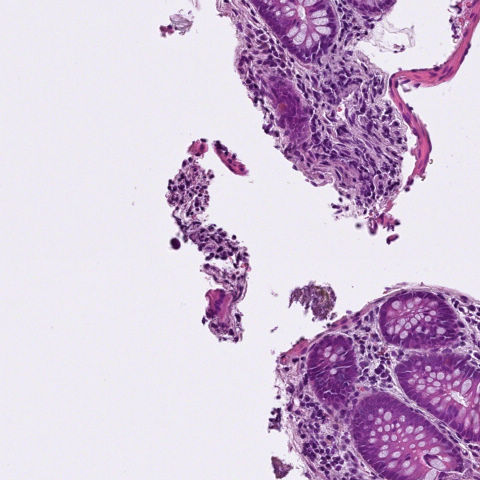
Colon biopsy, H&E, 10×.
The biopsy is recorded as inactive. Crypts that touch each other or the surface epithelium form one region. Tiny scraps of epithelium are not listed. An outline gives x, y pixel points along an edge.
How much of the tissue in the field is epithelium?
About 30%.
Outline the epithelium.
249,0 284,47 300,61 316,63 334,43 339,25 329,0
269,73 265,78 265,91 268,101 277,113 278,123 290,141 302,142 307,137 310,127 308,111 298,92 288,80 277,73
343,1 363,15 378,16 388,12 396,3 397,0 343,0
212,288 205,295 207,301 205,311 210,318 218,321 227,315 232,300 228,292 224,289
327,335 312,347 307,362 307,377 322,403 342,409 354,388 358,362 349,339 341,335
381,307 380,332 392,345 433,349 448,347 457,340 459,319 439,294 426,289 403,290
402,361 395,374 406,395 459,436 479,444 479,369 458,353 415,353
353,410 350,431 355,446 364,461 386,479 461,478 465,462 459,448 430,421 387,393 375,393 363,398